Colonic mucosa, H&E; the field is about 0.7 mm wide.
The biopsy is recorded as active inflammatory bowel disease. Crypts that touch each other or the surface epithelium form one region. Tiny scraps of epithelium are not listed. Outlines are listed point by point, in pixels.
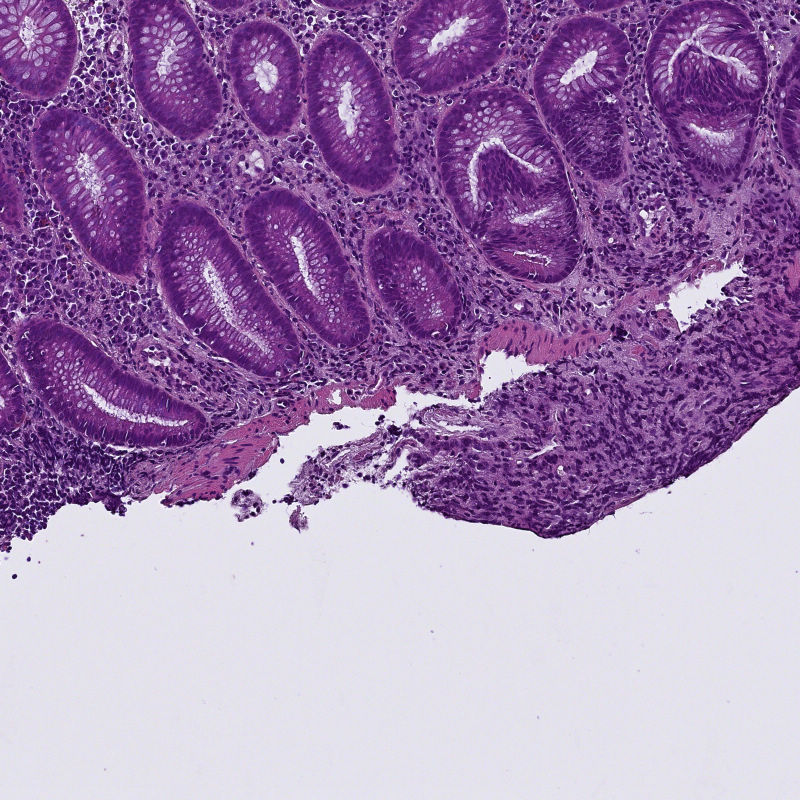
Epithelium:
(0, 0) (1, 75) (33, 96) (57, 93) (70, 77) (78, 52) (77, 30) (62, 0)
(52, 111) (39, 122) (32, 140) (47, 189) (92, 260) (118, 276) (138, 273) (148, 239) (145, 185) (136, 161) (110, 131) (85, 115)
(130, 0) (129, 47) (138, 99) (181, 139) (203, 135) (217, 121) (223, 102) (201, 34) (175, 0)
(255, 21) (234, 35) (228, 68) (246, 114) (263, 133) (274, 137) (287, 133) (300, 114) (301, 62) (293, 41) (281, 28)
(329, 34) (315, 45) (307, 63) (309, 127) (324, 160) (340, 178) (361, 190) (378, 191) (391, 183) (397, 170) (391, 101) (364, 49) (343, 34)
(393, 45) (402, 77) (427, 94) (441, 93) (478, 77) (501, 57) (507, 13) (501, 0) (423, 0) (405, 18)
(476, 91) (438, 131) (445, 193) (490, 264) (533, 286) (557, 285) (576, 268) (585, 233) (563, 159) (523, 96)
(576, 17) (564, 23) (546, 46) (534, 70) (533, 87) (541, 111) (568, 157) (607, 186) (623, 175) (627, 165) (621, 90) (630, 46) (622, 32) (607, 21)
(573, 1) (585, 9) (595, 12) (603, 12) (619, 7) (630, 0) (573, 0)
(722, 0) (693, 1) (672, 11) (654, 34) (644, 65) (651, 100) (674, 151) (712, 189) (738, 179) (752, 159) (770, 72) (752, 23)
(799, 36) (782, 66) (781, 74) (777, 81) (777, 84) (785, 93) (784, 107) (778, 121) (781, 144) (788, 159) (798, 171)
(0, 157) (0, 220) (12, 225) (20, 221) (24, 205) (16, 184) (4, 170)
(170, 202) (158, 215) (154, 255) (173, 311) (246, 371) (272, 381) (288, 376) (301, 350) (290, 321) (206, 208)
(260, 195) (246, 211) (246, 237) (282, 298) (333, 346) (348, 349) (362, 343) (372, 327) (330, 227) (288, 190) (275, 188)
(381, 230) (368, 240) (366, 261) (386, 311) (420, 341) (447, 340) (463, 313) (454, 276) (429, 243) (397, 228)
(0, 348) (0, 435) (21, 424) (26, 410) (22, 387)
(18, 330) (16, 348) (35, 390) (59, 420) (90, 439) (176, 448) (207, 429) (199, 409) (127, 373) (72, 328) (35, 319)
Epithelium makes up about 40% of the tissue, in 17 regions, 8 cut by the border.